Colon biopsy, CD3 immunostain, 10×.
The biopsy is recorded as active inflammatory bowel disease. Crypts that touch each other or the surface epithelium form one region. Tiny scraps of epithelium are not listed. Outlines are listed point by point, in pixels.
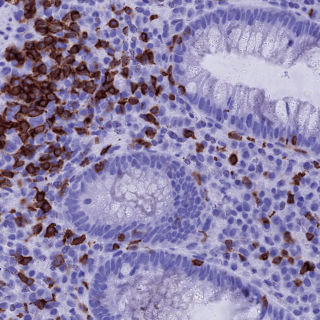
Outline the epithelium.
189,23 177,36 171,57 178,94 200,114 237,133 319,157 317,104 221,80 205,64 210,56 226,54 275,67 305,64 319,73 319,23 289,9 251,3 218,8
63,192 64,221 94,239 184,245 207,225 200,174 165,154 105,159 79,173
88,292 95,319 296,319 242,277 164,249 105,260
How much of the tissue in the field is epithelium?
About 35%.